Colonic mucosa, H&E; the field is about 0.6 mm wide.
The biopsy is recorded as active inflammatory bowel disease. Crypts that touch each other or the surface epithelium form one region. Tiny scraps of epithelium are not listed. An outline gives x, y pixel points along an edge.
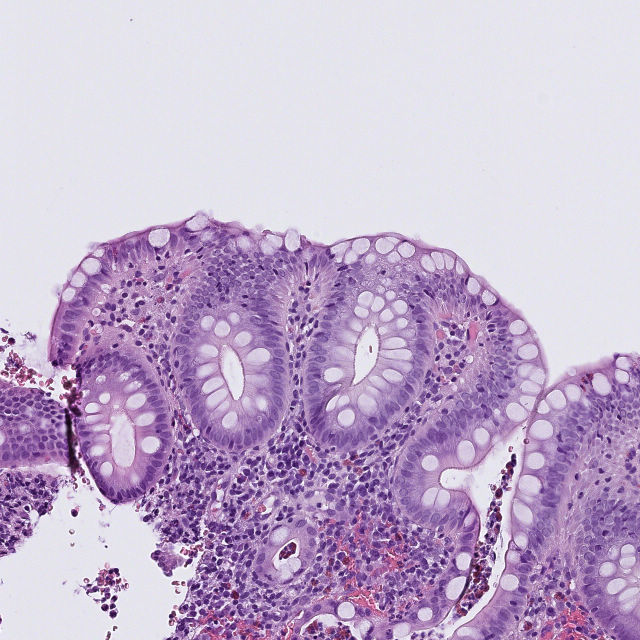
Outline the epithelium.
71,272 47,344 58,371 71,362 105,289 126,269 187,258 189,289 173,338 178,386 200,433 235,454 264,442 282,420 289,383 284,305 294,286 311,281 321,295 305,372 310,433 343,452 374,440 415,397 432,356 434,318 475,320 481,364 409,445 393,482 415,522 451,538 450,565 405,610 371,622 364,639 392,639 397,628 421,631 445,618 456,602 451,583 468,582 482,522 469,493 444,486 442,473 478,466 519,429 503,572 493,597 450,639 504,639 524,609 536,566 562,534 595,619 615,639 639,639 639,504 607,489 575,508 568,502 586,457 615,452 639,432 639,355 601,359 549,385 541,344 527,335 521,312 455,253 403,234 326,245 213,218 193,228 187,219 96,243; excluding 226,350 231,350 236,355 242,368 243,389 237,400 234,398 223,373 223,357; excluding 373,327 378,338 378,358 371,371 360,382 355,383 355,360 358,343 366,331
0,378 0,469 72,466 80,458 101,493 118,505 157,482 173,440 170,407 134,347 102,344 81,358 68,408 40,389; excluding 114,416 125,415 133,430 134,455 131,464 128,466 121,465 115,459 111,433
314,526 303,519 278,523 264,534 254,564 254,575 264,587 269,588 279,582 277,558 296,558 299,566 293,572 294,577 305,571 318,543 318,532
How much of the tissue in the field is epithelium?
About 55%.